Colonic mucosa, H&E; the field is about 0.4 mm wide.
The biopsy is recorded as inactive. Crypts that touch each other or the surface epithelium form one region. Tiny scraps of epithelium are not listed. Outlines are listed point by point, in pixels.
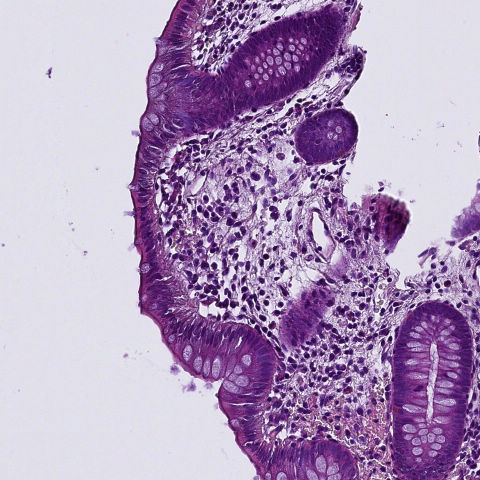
Epithelium makes up about 45% of the tissue, in 6 regions, 3 cut by the border.
Epithelium:
179,0 147,73 147,107 129,186 141,309 184,369 219,383 221,410 260,479 359,479 353,456 337,442 268,437 264,413 277,364 273,348 251,328 210,319 195,308 167,257 157,203 163,165 179,142 307,88 334,56 346,20 331,6 300,11 254,33 212,74 194,63 195,35 208,0
349,112 344,109 329,109 300,125 296,132 295,144 307,162 313,165 324,164 344,156 355,146 359,127
385,202 379,207 384,216 381,224 381,233 384,242 390,247 394,247 406,230 408,216 400,204
479,184 475,188 475,194 469,205 454,222 452,229 454,238 465,238 479,231
332,275 315,280 283,317 280,333 289,347 304,343 334,303 339,281
438,300 407,316 393,349 390,448 400,479 444,479 466,431 473,335 465,317